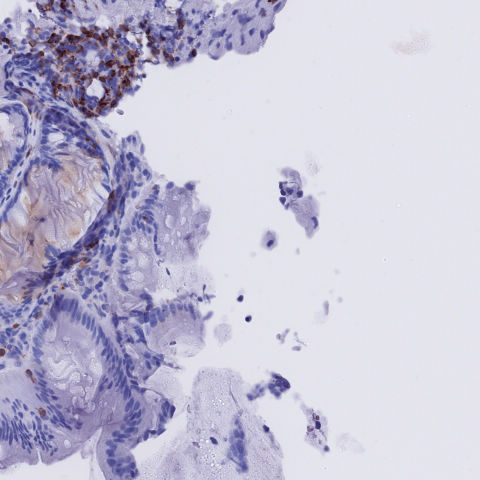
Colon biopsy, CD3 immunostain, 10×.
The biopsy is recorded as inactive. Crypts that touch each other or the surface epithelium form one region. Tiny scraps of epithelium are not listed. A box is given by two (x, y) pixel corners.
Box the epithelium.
(0, 108)-(118, 322)
(0, 103)-(31, 202)
(0, 182)-(210, 479)
(277, 167)-(318, 236)
(245, 372)-(291, 402)
(226, 414)-(255, 475)
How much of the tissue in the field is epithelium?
About 50%.